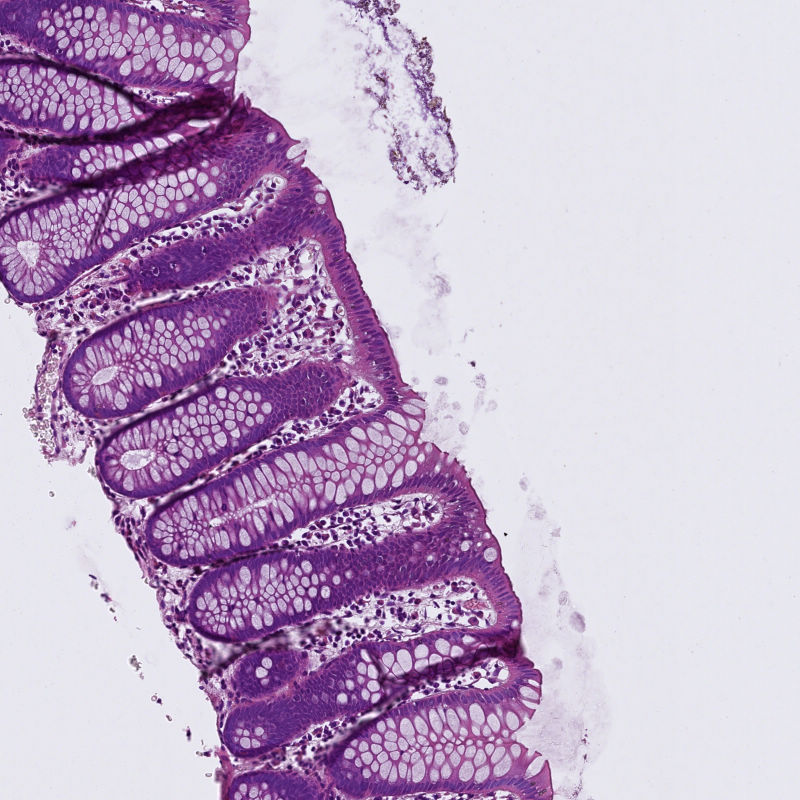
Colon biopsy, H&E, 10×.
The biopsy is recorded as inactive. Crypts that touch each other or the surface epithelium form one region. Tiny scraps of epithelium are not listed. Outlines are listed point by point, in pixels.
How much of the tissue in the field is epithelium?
About 70%.
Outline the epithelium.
(0, 0) (0, 32) (52, 57) (0, 58) (0, 120) (65, 137) (23, 167) (32, 182) (63, 189) (0, 220) (0, 281) (14, 299) (54, 299) (135, 243) (276, 175) (282, 189) (250, 226) (155, 252) (128, 272) (123, 291) (179, 290) (306, 244) (321, 258) (351, 330) (349, 361) (220, 378) (115, 428) (96, 453) (102, 481) (133, 500) (161, 497) (289, 421) (324, 411) (356, 376) (380, 396) (377, 409) (154, 510) (144, 534) (157, 558) (180, 569) (222, 565) (191, 593) (195, 631) (237, 645) (374, 592) (472, 579) (496, 614) (490, 626) (360, 642) (288, 692) (236, 708) (223, 731) (227, 748) (258, 759) (313, 725) (499, 661) (507, 677) (495, 687) (417, 699) (362, 722) (333, 746) (325, 772) (353, 799) (496, 792) (554, 799) (548, 763) (534, 772) (538, 756) (517, 738) (540, 703) (543, 677) (523, 648) (523, 608) (464, 468) (423, 439) (424, 400) (402, 377) (330, 192) (284, 127) (236, 91) (252, 33) (249, 0) (179, 0) (209, 17) (121, 0); excluding (442, 510) (439, 520) (424, 530) (397, 533) (358, 548) (332, 546) (305, 552) (274, 550) (257, 553) (310, 522) (344, 509) (381, 503) (405, 495) (426, 494)
(277, 298) (249, 287) (139, 308) (73, 352) (61, 391) (84, 417) (131, 416) (199, 382) (237, 342) (269, 322)
(307, 657) (284, 644) (258, 650) (240, 663) (233, 686) (242, 695) (255, 699) (271, 695) (301, 674)
(222, 794) (222, 799) (319, 799) (320, 797) (318, 787) (311, 779) (296, 773) (266, 769) (239, 775)